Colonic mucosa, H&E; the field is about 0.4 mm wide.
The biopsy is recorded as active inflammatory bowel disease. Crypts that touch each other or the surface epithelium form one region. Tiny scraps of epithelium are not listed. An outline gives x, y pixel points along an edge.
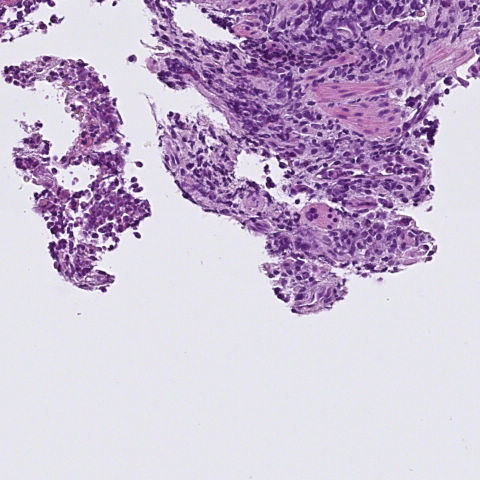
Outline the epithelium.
There is no epithelium in this field.